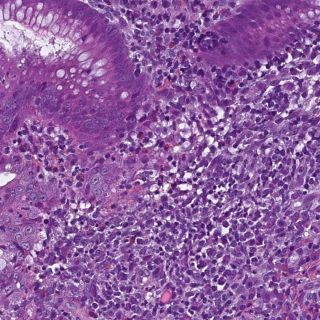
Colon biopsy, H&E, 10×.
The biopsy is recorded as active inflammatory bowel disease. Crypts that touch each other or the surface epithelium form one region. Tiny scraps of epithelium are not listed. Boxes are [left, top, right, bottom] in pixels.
Epithelium:
[0, 0, 148, 304]
[203, 0, 319, 64]
Epithelium makes up about 25% of the tissue, in 2 regions, 2 cut by the border.